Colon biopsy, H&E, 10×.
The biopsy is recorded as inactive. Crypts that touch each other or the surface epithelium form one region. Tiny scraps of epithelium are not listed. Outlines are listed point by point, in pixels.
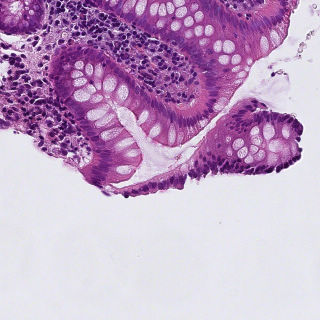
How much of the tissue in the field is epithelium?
About 60%.
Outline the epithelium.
0,0 0,31 23,37 36,32 42,25 45,14 43,0
51,64 54,90 90,143 90,161 82,173 100,190 133,198 179,190 188,180 277,173 301,158 300,122 248,98 216,122 186,162 148,180 115,186 128,180 143,159 119,111 128,111 151,143 175,147 187,142 221,111 253,65 282,45 299,0 266,0 247,16 215,0 90,0 187,57 200,84 196,101 185,107 164,103 91,47 67,47